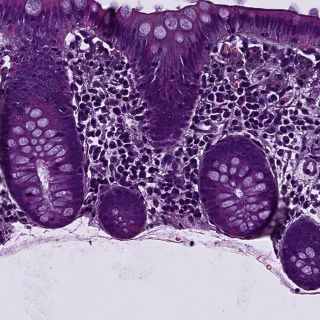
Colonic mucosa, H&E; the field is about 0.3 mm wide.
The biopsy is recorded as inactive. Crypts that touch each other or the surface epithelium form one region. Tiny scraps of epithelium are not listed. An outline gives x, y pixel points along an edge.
Epithelium:
(8, 189) (39, 227) (60, 229) (81, 214) (85, 156) (62, 62) (76, 29) (91, 29) (128, 58) (148, 108) (144, 130) (167, 149) (187, 127) (202, 67) (221, 40) (252, 36) (319, 49) (319, 17) (206, 0) (151, 13) (95, 0) (0, 0) (0, 35) (14, 46) (0, 112)
(115, 188) (102, 196) (98, 206) (98, 220) (109, 235) (127, 241) (144, 229) (147, 210) (140, 195) (126, 188)
(229, 137) (201, 163) (201, 200) (211, 221) (226, 235) (252, 240) (270, 227) (280, 196) (263, 153) (244, 137)
(305, 217) (287, 232) (281, 247) (281, 263) (294, 283) (314, 291) (319, 289) (319, 227)
Epithelium makes up about 50% of the tissue, in 4 regions, 2 cut by the border.